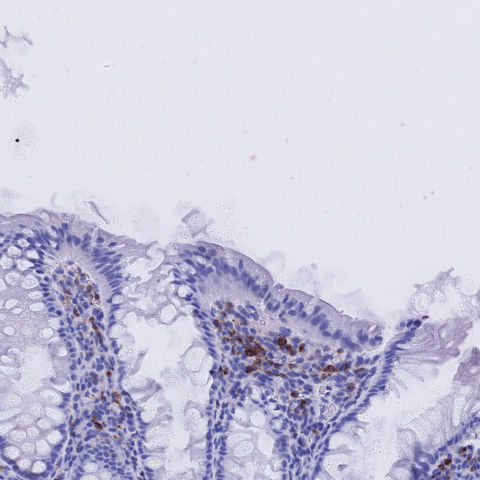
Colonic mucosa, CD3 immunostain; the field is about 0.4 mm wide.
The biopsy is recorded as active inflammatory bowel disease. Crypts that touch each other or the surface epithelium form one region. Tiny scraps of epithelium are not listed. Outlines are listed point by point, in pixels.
Epithelium:
(0, 212) (0, 455) (24, 479) (53, 471) (78, 377) (78, 352) (50, 278) (61, 258) (75, 259) (101, 286) (116, 384) (134, 414) (147, 479) (289, 479) (287, 423) (263, 385) (248, 383) (221, 404) (213, 299) (252, 300) (280, 322) (350, 351) (384, 342) (381, 321) (287, 287) (232, 247) (205, 238) (139, 242) (46, 208); excluding (40, 348) (45, 352) (51, 365) (51, 373) (40, 381) (41, 384) (35, 389) (30, 390) (27, 388) (27, 391) (23, 393) (16, 386) (17, 383) (22, 385) (23, 388) (26, 386) (21, 382) (25, 374) (22, 371) (22, 367) (25, 365) (26, 359) (34, 348); excluding (130, 313) (138, 320) (143, 319) (147, 323) (155, 322) (164, 326) (190, 316) (198, 331) (179, 358) (177, 368) (182, 380) (188, 380) (192, 386) (202, 390) (208, 387) (207, 397) (202, 402) (189, 399) (181, 410) (182, 424) (188, 433) (188, 440) (179, 455) (181, 458) (187, 455) (196, 467) (190, 466) (173, 473) (166, 468) (168, 447) (165, 443) (157, 442) (157, 433) (171, 429) (174, 420) (173, 405) (165, 397) (163, 385) (155, 379) (147, 377) (135, 383) (131, 382) (140, 370) (146, 352) (142, 350) (135, 354) (131, 347) (135, 339) (127, 330) (125, 320)
(472, 321) (457, 315) (444, 321) (434, 321) (425, 315) (416, 315) (412, 302) (408, 315) (400, 321) (385, 348) (376, 380) (362, 400) (333, 426) (321, 445) (309, 479) (367, 479) (364, 471) (355, 469) (364, 456) (351, 449) (347, 443) (332, 447) (331, 440) (340, 436) (361, 447) (363, 435) (370, 423) (359, 416) (369, 409) (372, 401) (384, 400) (391, 392) (397, 395) (399, 387) (406, 387) (398, 373) (414, 376) (418, 366) (438, 366) (457, 357) (472, 328)
(478, 351) (473, 350) (460, 363) (450, 392) (421, 416) (429, 425) (422, 436) (412, 425) (396, 429) (402, 446) (387, 473) (389, 479) (422, 479) (451, 449) (479, 439)
(135, 479) (109, 440) (87, 448) (79, 457) (70, 479)
Epithelium makes up about 65% of the tissue, in 4 regions, 4 cut by the border.